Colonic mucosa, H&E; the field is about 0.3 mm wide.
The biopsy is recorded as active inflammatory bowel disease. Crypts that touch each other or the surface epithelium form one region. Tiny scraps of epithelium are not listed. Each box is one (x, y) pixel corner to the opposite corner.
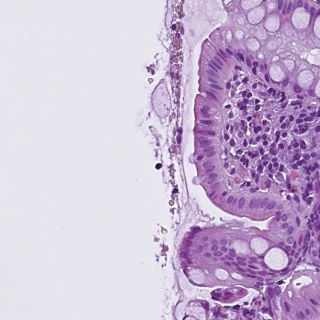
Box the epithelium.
(178, 0) to (319, 319)
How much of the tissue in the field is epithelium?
About 55%.